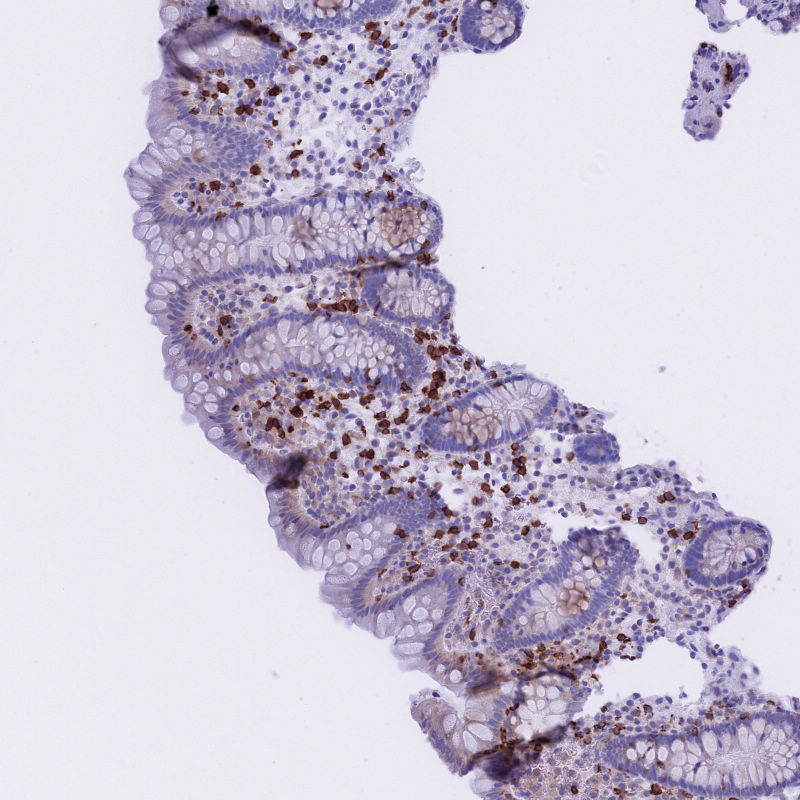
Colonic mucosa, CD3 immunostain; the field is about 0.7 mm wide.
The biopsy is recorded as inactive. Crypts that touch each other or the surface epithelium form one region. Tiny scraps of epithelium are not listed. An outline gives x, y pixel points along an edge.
Epithelium:
159,0 162,68 149,87 150,141 124,179 138,206 132,235 151,265 144,308 163,336 163,375 206,440 264,485 267,523 279,548 302,570 324,573 322,599 346,623 379,640 391,638 394,656 408,671 427,674 462,700 459,707 433,695 410,704 439,759 460,778 472,772 471,788 481,799 518,799 509,789 515,750 563,743 581,724 588,689 569,670 514,674 449,650 444,636 466,594 454,567 432,568 411,587 375,595 378,579 411,539 445,516 435,492 407,489 335,526 318,523 298,495 303,455 255,446 239,420 249,394 298,377 409,395 427,377 425,350 372,318 321,307 269,313 223,343 204,341 194,324 204,290 359,267 360,295 378,317 406,328 444,324 455,312 456,288 432,266 444,237 441,207 410,190 342,186 205,215 174,201 189,181 249,170 270,151 258,133 204,116 192,100 194,84 277,71 285,50 273,24 296,32 346,31 388,19 403,0
464,8 459,30 463,40 472,48 496,52 520,36 524,10 517,0 477,0
742,1 743,5 756,13 772,31 789,30 799,21 799,0
560,390 530,373 505,376 436,411 422,425 421,437 432,450 474,453 529,437 550,419 560,405
574,444 575,453 581,461 590,466 604,467 618,460 619,448 610,436 584,436 578,438
633,544 611,529 573,532 556,562 515,597 498,621 495,646 509,652 559,643 590,625 615,600 637,561
767,530 746,519 715,522 703,530 683,557 685,573 704,587 737,583 750,576 769,558 772,538
799,787 799,715 749,712 682,732 613,737 599,746 604,761 619,772 702,797 769,797
Epithelium makes up about 50% of the tissue, in 8 regions, 4 cut by the border.